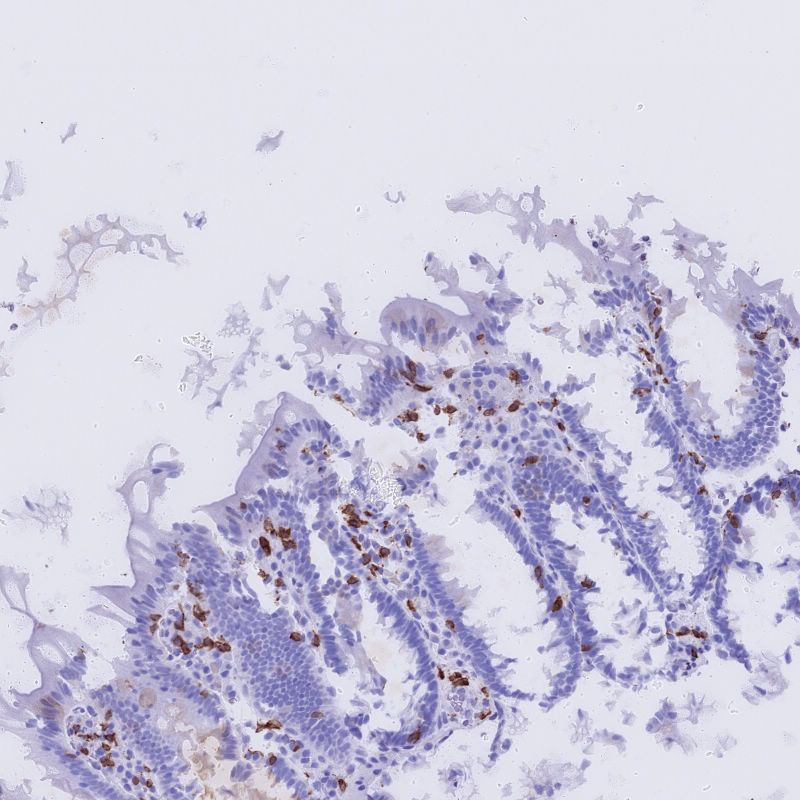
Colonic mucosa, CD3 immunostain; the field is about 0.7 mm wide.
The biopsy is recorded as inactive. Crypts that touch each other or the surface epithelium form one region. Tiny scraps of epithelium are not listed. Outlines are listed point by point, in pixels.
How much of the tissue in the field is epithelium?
About 65%.
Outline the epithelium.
781,279 759,284 752,274 738,268 723,287 717,280 723,256 690,259 703,272 695,282 701,301 735,335 741,399 735,405 739,422 724,433 715,425 720,416 709,404 710,396 701,390 701,381 681,378 678,369 686,362 671,354 673,339 668,330 685,313 686,298 676,299 672,288 648,270 638,245 599,238 580,258 582,280 596,285 589,298 611,318 602,324 594,319 580,328 577,349 597,358 614,346 620,356 625,351 620,336 626,322 639,317 646,323 659,356 671,414 664,411 654,385 638,365 628,379 632,384 629,398 636,402 636,414 646,414 643,445 668,451 668,462 655,474 672,482 660,483 657,492 686,510 688,523 701,532 694,536 699,542 698,562 703,567 690,576 689,589 683,572 675,566 660,566 667,562 662,551 671,547 660,516 654,518 654,510 638,503 628,505 628,496 621,494 627,483 620,477 628,473 632,453 608,441 605,431 584,424 590,404 580,406 565,399 589,387 595,375 579,380 570,373 552,390 549,379 541,380 539,358 528,350 509,351 505,333 524,299 507,287 502,274 493,273 485,257 472,256 470,261 476,269 489,273 488,280 495,284 491,293 463,290 455,276 445,292 461,300 465,313 425,298 399,297 379,316 381,339 369,340 345,328 342,298 332,284 327,284 324,290 330,306 321,309 325,318 304,318 300,322 307,330 294,329 295,342 306,348 297,354 304,363 307,386 361,420 384,417 404,400 479,363 508,360 530,377 536,389 552,398 570,436 590,456 589,467 601,497 567,459 547,449 531,449 512,470 511,487 529,531 567,587 567,599 509,512 480,490 467,510 477,522 490,522 529,567 537,593 544,593 539,603 545,607 538,625 553,622 555,627 539,650 553,652 559,670 544,669 550,689 539,697 506,682 515,673 509,665 518,660 491,650 494,642 485,635 489,631 486,625 464,622 477,591 460,586 455,577 442,577 450,571 445,559 452,554 444,537 423,531 412,519 408,521 406,542 429,596 490,692 517,703 537,700 547,713 575,692 586,663 605,679 640,690 656,677 667,679 663,667 648,667 652,664 650,648 668,642 665,629 647,623 648,613 663,614 679,602 692,606 706,595 710,622 720,641 746,671 754,670 757,657 737,639 741,633 736,625 739,617 727,607 731,593 726,587 731,570 743,574 749,583 763,577 763,565 752,559 755,531 744,524 744,518 752,507 766,519 775,518 783,502 799,527 799,476 759,477 721,522 702,474 707,470 742,474 763,465 780,443 780,416 785,410 783,367 790,349 799,353 799,312 793,295 781,290; excluding 553,504 566,504 572,512 571,520 577,526 581,525 581,519 584,516 594,520 599,519 602,526 598,533 603,541 606,539 609,541 614,554 626,565 623,574 626,577 634,578 633,587 635,589 641,588 644,593 653,595 652,601 647,601 645,605 639,598 636,598 631,605 621,601 618,605 619,610 613,616 612,626 618,635 627,635 632,640 639,639 643,635 653,635 633,656 638,663 636,665 625,665 618,671 614,665 614,657 612,655 608,657 602,653 610,646 618,648 621,643 612,635 599,633 594,626 589,608 595,603 586,596 590,593 599,594 601,589 595,580 578,573 578,559 583,555 579,547 575,544 568,544 555,536 555,528 560,523 560,519 551,513; excluding 326,356 334,357 335,355 359,354 366,357 367,360 365,363 359,362 357,364 361,373 360,388 358,389 353,385 346,386 342,375 338,371 341,366 338,364 334,369 327,369 322,364
313,404 283,393 276,408 261,417 265,428 233,492 202,507 215,533 196,521 160,528 153,516 153,491 145,511 125,501 124,550 134,582 97,585 97,602 87,609 124,627 126,654 112,662 111,680 89,689 83,676 90,645 56,625 35,624 26,649 40,685 29,692 15,690 11,703 0,687 0,731 23,741 27,758 45,769 53,787 73,799 140,799 105,779 71,748 67,716 85,701 119,727 165,799 339,799 320,795 283,757 244,751 219,697 171,663 158,639 164,612 185,584 195,618 233,647 242,690 258,713 291,729 337,767 357,766 370,709 361,705 345,713 338,707 336,690 289,610 262,607 247,577 230,568 218,535 237,553 258,533 281,546 305,593 325,665 339,677 352,669 368,674 371,693 385,680 367,655 359,627 363,601 374,603 377,622 399,642 398,652 407,654 415,671 405,674 404,682 413,684 397,716 399,728 379,727 369,737 406,749 433,733 443,671 416,622 365,568 332,509 350,489 368,495 372,461 362,441 351,447; excluding 314,532 317,533 318,538 327,546 328,551 335,561 333,574 329,576 324,583 320,582 320,572 317,569 316,564 312,561 310,535
435,451 428,449 416,456 408,456 404,466 397,465 393,469 391,479 400,497 416,494 431,480 438,465
787,556 777,563 775,568 782,574 787,572 797,574 798,585 791,587 786,593 786,607 799,618 799,558
531,786 536,794 549,797 556,792 575,789 584,783 583,771 569,762 553,764 542,760 532,773
666,699 647,722 645,730 657,737 664,748 668,750 675,744 683,748 686,746 686,738 678,727 683,719 675,704